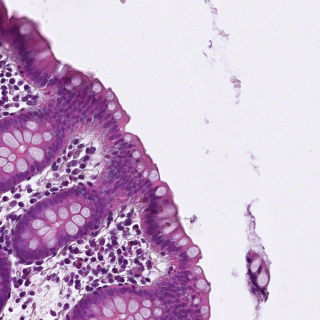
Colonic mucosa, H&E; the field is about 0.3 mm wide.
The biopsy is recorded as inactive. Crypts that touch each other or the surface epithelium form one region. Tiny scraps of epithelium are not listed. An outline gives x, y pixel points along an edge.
Epithelium:
0,0 0,48 45,96 38,106 0,121 0,196 42,172 75,135 90,135 101,146 102,170 95,183 55,193 19,219 12,232 16,255 28,262 53,256 97,230 119,206 132,205 147,240 166,263 165,273 146,287 97,289 66,319 209,319 211,283 198,263 201,251 186,232 157,165 140,138 126,130 130,116 100,80 58,59 36,23 10,12
0,251 0,315 12,291 12,268 8,259
251,250 246,255 248,286 252,294 262,296 268,290 270,269 262,255 255,250
Epithelium makes up about 60% of the tissue, in 3 regions, 2 cut by the border.